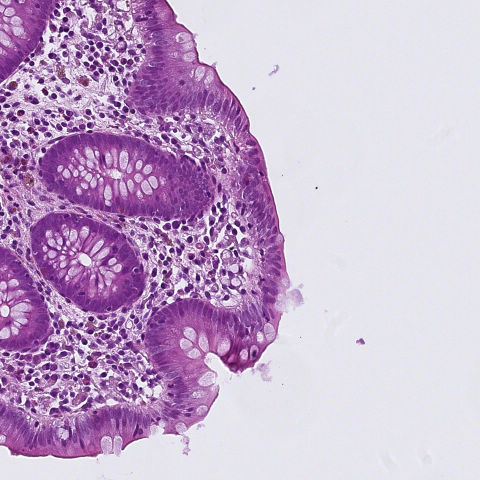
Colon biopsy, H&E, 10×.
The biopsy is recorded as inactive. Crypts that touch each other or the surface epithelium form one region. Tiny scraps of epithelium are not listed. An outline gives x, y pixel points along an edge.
Epithelium makes up about 50% of the tissue, in 5 regions, 3 cut by the border.
Epithelium:
166,0 107,0 126,3 146,48 130,96 142,113 201,115 231,137 238,157 239,205 260,255 259,275 236,306 186,298 153,315 145,347 164,389 145,406 107,406 39,422 0,399 0,446 17,455 92,457 104,450 106,440 125,447 147,438 159,426 166,434 179,435 203,420 218,396 207,354 239,372 254,365 278,333 290,279 263,151 241,102 215,67 200,60 195,37 177,21
67,0 0,0 0,84 39,46 53,8
0,245 0,348 22,351 45,339 51,321 27,269
31,229 30,244 39,269 81,310 111,312 141,296 147,283 144,267 126,238 113,228 74,213 50,213
40,165 49,191 106,214 185,220 203,215 216,195 209,173 188,157 110,132 72,135